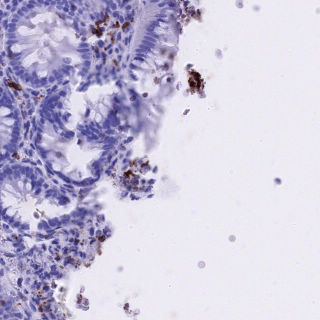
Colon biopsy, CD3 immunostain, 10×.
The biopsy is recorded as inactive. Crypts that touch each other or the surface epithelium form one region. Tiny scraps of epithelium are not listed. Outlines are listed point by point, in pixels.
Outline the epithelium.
0,86 0,162 17,152 22,133 22,118 13,97
23,4 6,30 5,49 15,75 36,87 86,78 92,60 87,27 107,0 29,0
179,0 141,0 142,15 124,74 114,91 94,103 85,98 85,110 73,129 66,127 72,121 67,106 70,93 44,98 32,140 49,174 73,187 90,188 111,165 120,141 143,130 151,104 136,90 135,73 160,74 171,68 183,31; excluding 73,142 85,151 96,150 98,152 97,155 86,165 86,170 88,173 86,176 84,176 83,173 76,166 68,171 66,170 69,165 66,156 67,147
0,172 0,218 18,231 32,231 29,221 23,220 19,213 19,205 26,203 30,199 35,201 35,210 32,216 37,220 36,228 39,231 47,231 72,223 93,222 94,212 78,206 70,212 53,217 47,216 44,211 40,210 37,206 44,201 50,205 67,209 73,199 57,187 49,184 32,168 14,164
0,271 0,319 25,319
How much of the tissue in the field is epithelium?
About 50%.